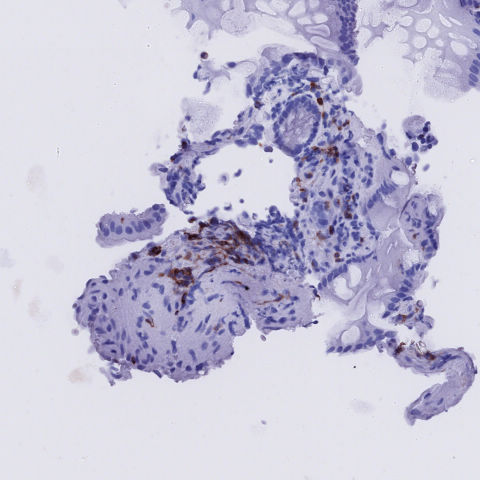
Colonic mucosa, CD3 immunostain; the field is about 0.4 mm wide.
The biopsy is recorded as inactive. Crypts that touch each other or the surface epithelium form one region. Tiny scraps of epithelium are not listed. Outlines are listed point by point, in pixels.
Epithelium makes up about 35% of the tissue, in 6 regions, 2 cut by the border.
Epithelium:
179,0 178,8 187,14 189,28 201,22 214,32 225,30 231,15 265,15 289,23 294,33 312,48 295,50 282,44 264,47 247,78 248,96 256,94 267,79 294,63 307,64 334,77 343,88 350,88 358,80 359,36 363,29 359,21 361,0
192,77 199,81 206,82 203,92 207,93 215,78 220,76 226,76 229,80 230,77 227,71 229,69 235,68 241,63 239,61 228,61 220,69 214,69 212,67 212,62 210,60 202,60 192,73
306,96 290,100 272,125 275,144 289,156 300,153 315,139 320,129 321,111
379,2 384,19 366,25 370,39 381,38 395,27 405,34 407,59 431,55 431,84 437,94 479,91 479,0
168,210 165,205 157,203 141,212 107,213 96,224 95,240 104,248 151,239 162,232
398,159 381,163 378,184 361,208 372,248 334,268 316,286 319,295 340,307 347,318 325,340 328,354 356,354 396,337 395,328 382,323 413,300 439,248 442,201 418,190 415,177